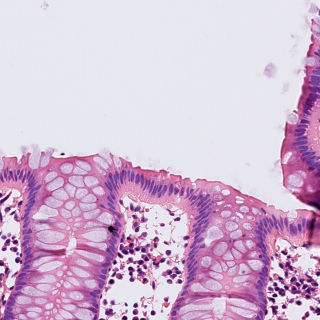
Colonic mucosa, H&E; the field is about 0.3 mm wide.
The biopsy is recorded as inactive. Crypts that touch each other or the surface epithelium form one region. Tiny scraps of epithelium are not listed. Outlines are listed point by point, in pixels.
Epithelium makes up about 70% of the tissue, in 1 region, 1 cut by the border.
Epithelium:
319,9 281,152 283,183 305,208 291,217 218,181 111,156 42,153 34,165 26,154 0,156 0,193 21,199 20,268 1,319 99,319 126,198 186,215 185,281 169,319 264,319 277,240 319,247